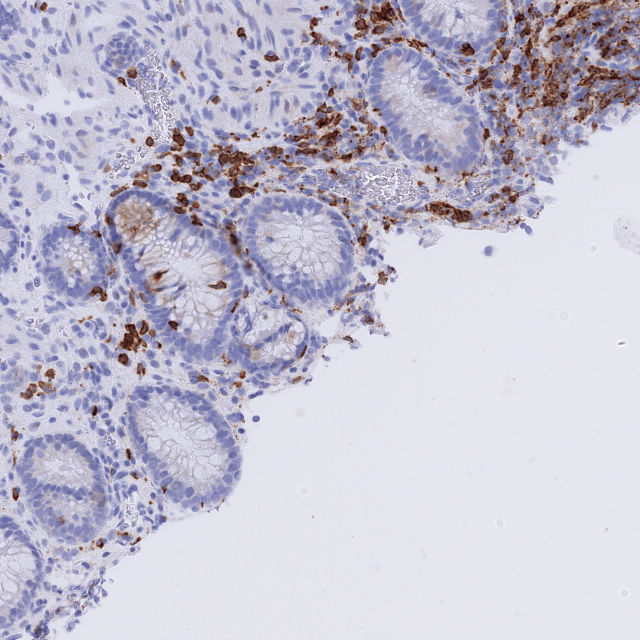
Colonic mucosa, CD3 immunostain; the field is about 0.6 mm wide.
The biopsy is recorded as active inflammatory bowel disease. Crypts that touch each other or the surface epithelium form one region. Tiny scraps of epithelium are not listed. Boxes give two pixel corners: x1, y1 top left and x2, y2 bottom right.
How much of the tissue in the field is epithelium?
About 30%.
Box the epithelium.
x1=0 y1=0 x2=22 y2=42
x1=105 y1=32 x2=149 y2=69
x1=368 y1=44 x2=482 y2=178
x1=401 y1=0 x2=508 y2=54
x1=0 y1=207 x2=21 y2=276
x1=39 y1=223 x2=112 y2=303
x1=104 y1=187 x2=355 y2=379
x1=126 y1=383 x2=242 y2=509
x1=16 y1=431 x2=109 y2=543
x1=0 y1=515 x2=45 y2=629